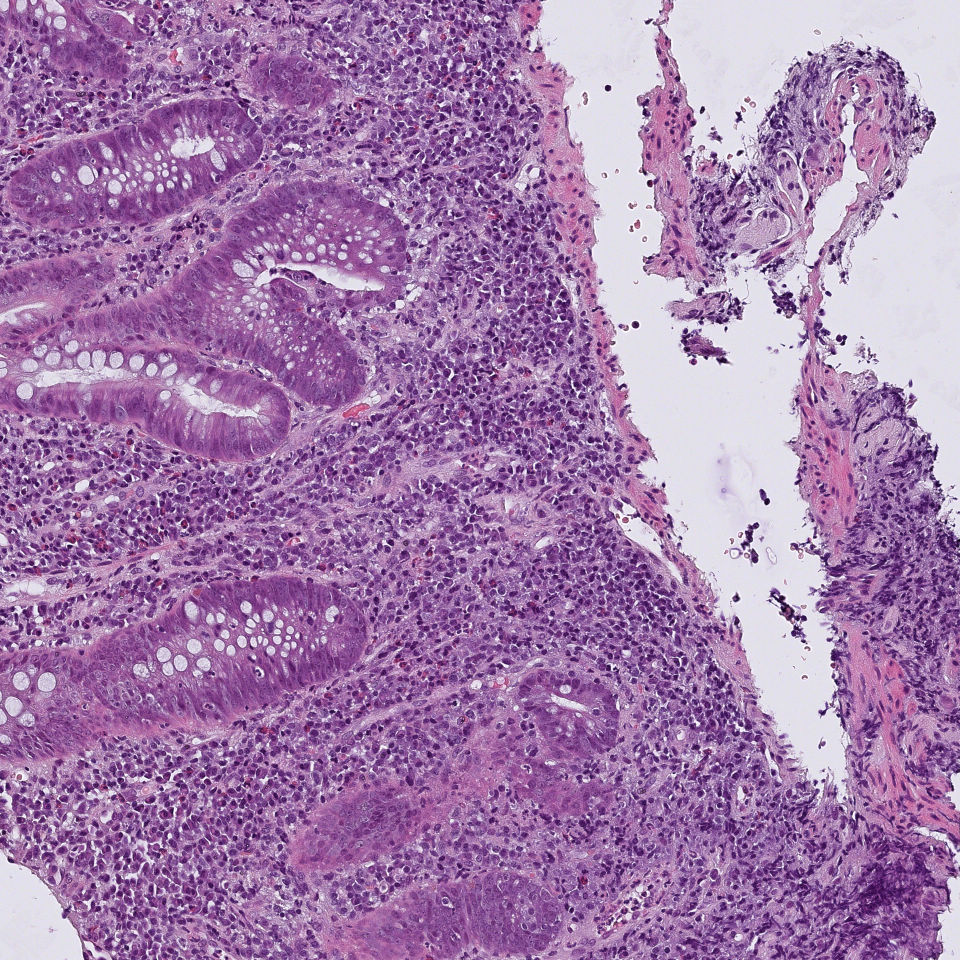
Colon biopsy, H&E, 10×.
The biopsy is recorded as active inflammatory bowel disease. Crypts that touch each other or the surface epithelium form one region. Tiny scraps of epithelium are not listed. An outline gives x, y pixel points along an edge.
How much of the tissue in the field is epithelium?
About 20%.
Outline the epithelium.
0,58 8,34 20,32 59,65 118,80 130,58 115,39 150,34 158,18 138,0 52,0 57,9 45,0 0,0
264,141 235,104 184,100 43,153 16,172 8,198 43,227 77,229 99,219 145,226 219,190 258,159
251,63 250,85 285,106 312,111 335,96 334,82 315,64 298,55 268,54
405,227 348,183 295,180 245,206 223,240 180,276 119,306 82,313 111,278 107,260 83,255 0,273 0,316 14,310 15,319 0,324 0,407 136,426 214,460 270,454 292,419 284,393 164,343 251,361 305,401 339,413 366,387 356,349 313,314 302,288 283,278 256,282 269,262 334,269 379,286 341,289 343,305 384,306 404,286; excluding 183,386 189,385 197,391 201,391 210,401 219,402 222,405 222,408 218,411 211,410 208,413 205,413 202,407 192,405 182,394; excluding 126,374 125,377 107,377 90,383 67,381 48,386 41,386 37,382 37,376 43,372 80,370 82,368 80,364 80,357 82,355 87,355 91,358 96,354 102,354 103,365 105,367 118,372 124,372
368,622 334,588 276,575 201,586 87,648 0,655 0,766 77,754 107,734 222,727 350,670
513,794 516,799 527,802 534,809 571,819 599,818 606,814 616,799 612,782 608,778 591,777 582,783 572,776 560,774 553,766 539,759 534,760 528,767 528,784
514,685 513,700 535,718 552,755 583,757 601,753 615,743 621,716 613,692 602,683 540,669 527,672
423,813 411,801 387,789 342,796 322,812 315,826 297,843 297,858 303,866 315,870 372,861 414,840 421,831
561,904 549,887 513,872 418,890 359,921 349,959 450,958 470,946 533,955 562,929